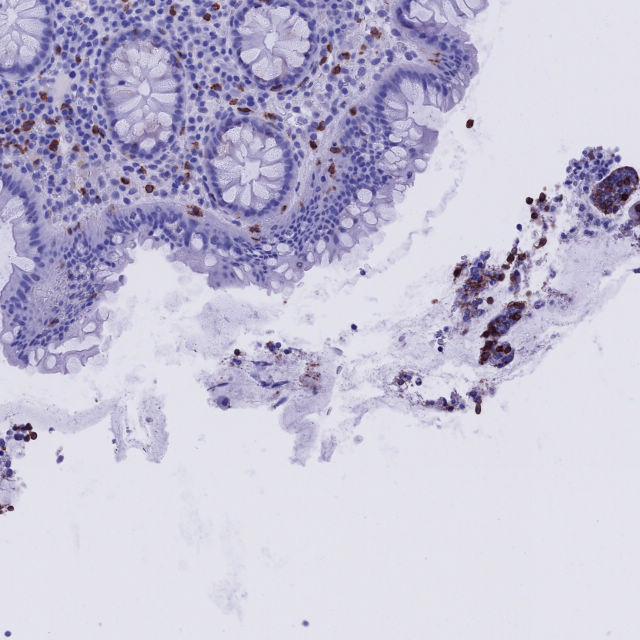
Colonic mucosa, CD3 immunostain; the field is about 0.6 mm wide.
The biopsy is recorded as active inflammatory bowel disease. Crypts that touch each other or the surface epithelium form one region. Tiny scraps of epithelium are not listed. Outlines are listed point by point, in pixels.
Epithelium:
(489, 0) (398, 0) (396, 23) (432, 64) (394, 69) (339, 125) (338, 158) (317, 169) (291, 211) (286, 208) (297, 167) (289, 141) (257, 118) (222, 123) (206, 147) (204, 165) (223, 208) (244, 220) (267, 221) (267, 230) (252, 237) (167, 202) (112, 206) (59, 230) (46, 220) (27, 180) (0, 163) (0, 221) (10, 227) (16, 257) (0, 293) (0, 343) (9, 364) (42, 374) (85, 366) (99, 347) (66, 345) (101, 339) (101, 304) (119, 289) (138, 247) (165, 248) (169, 262) (203, 276) (213, 289) (254, 286) (276, 294) (379, 232) (416, 175) (427, 170) (438, 134) (419, 112) (454, 108) (479, 70) (467, 25)
(0, 0) (0, 73) (31, 75) (48, 58) (53, 42) (51, 0)
(133, 29) (104, 51) (99, 93) (113, 140) (131, 157) (149, 160) (177, 137) (186, 108) (185, 81) (170, 43) (151, 29)
(250, 0) (232, 19) (235, 58) (262, 89) (281, 90) (295, 84) (313, 66) (318, 46) (315, 21) (286, 0)
(628, 168) (618, 170) (595, 189) (593, 202) (604, 212) (617, 212) (631, 199) (633, 183) (631, 171)
Epithelium makes up about 40% of the tissue, in 5 regions, 3 cut by the border.